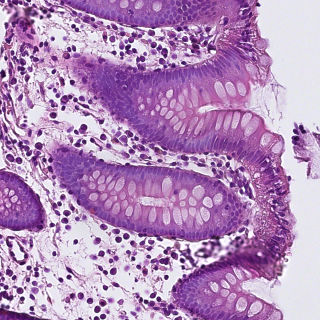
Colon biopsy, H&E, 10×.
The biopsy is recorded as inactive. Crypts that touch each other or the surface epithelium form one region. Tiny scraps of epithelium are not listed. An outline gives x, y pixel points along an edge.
Epithelium makes up about 50% of the tissue, in 2 regions, 2 cut by the border.
Epithelium:
58,0 134,28 218,24 224,30 215,53 198,64 139,72 80,56 72,72 114,119 146,141 178,154 223,154 241,163 255,190 256,213 224,184 192,170 119,164 67,145 53,150 52,163 61,186 86,211 135,234 195,243 247,222 252,235 242,250 196,270 172,294 182,310 201,319 283,319 274,305 243,288 277,274 295,223 281,158 285,140 251,107 253,85 272,64 257,23 259,0
0,170 0,228 15,232 43,229 47,215 39,196 20,176